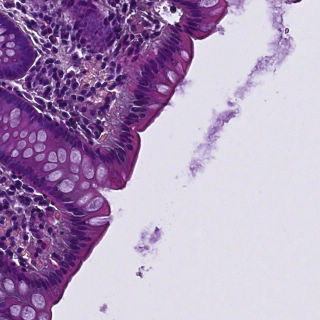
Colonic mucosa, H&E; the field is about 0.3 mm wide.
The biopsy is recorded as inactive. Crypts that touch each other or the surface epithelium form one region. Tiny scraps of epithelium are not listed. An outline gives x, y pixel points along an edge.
Epithelium makes up about 50% of the tissue, in 3 regions, 3 cut by the border.
Epithelium:
(0, 10) (0, 80) (15, 80) (28, 71) (35, 51) (28, 36)
(226, 0) (166, 0) (181, 17) (133, 64) (111, 111) (108, 133) (98, 144) (0, 88) (0, 164) (49, 196) (59, 211) (55, 243) (35, 272) (0, 253) (0, 319) (52, 319) (52, 308) (110, 225) (112, 210) (105, 193) (123, 189) (130, 180) (140, 134) (184, 83) (194, 42) (217, 30) (229, 10)
(63, 1) (63, 6) (72, 20) (73, 28) (83, 47) (91, 52) (101, 52) (113, 44) (115, 40) (113, 26) (90, 0)